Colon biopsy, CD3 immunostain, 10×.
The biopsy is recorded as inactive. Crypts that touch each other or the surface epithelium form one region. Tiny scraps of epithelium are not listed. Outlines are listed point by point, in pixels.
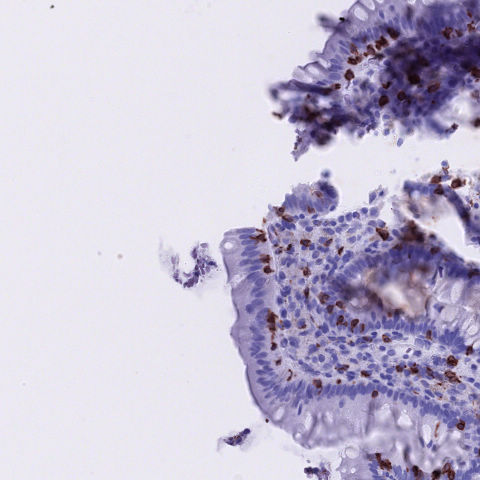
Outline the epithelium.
479,0 356,0 331,24 323,48 290,81 274,87 280,114 298,122 336,113 347,72 364,55 389,41 443,35 479,21
225,234 220,251 233,299 233,343 262,414 306,448 342,447 339,479 389,479 384,471 397,479 479,479 479,415 381,383 295,373 274,344 275,283 265,235 255,227
337,192 327,180 302,184 285,197 280,209 283,212 322,214 336,203
321,296 328,321 341,330 422,335 479,358 479,268 424,237 361,256
402,184 403,205 414,218 421,222 437,222 444,216 454,215 470,239 479,237 479,225 462,199 448,187 407,180
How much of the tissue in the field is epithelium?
About 50%.